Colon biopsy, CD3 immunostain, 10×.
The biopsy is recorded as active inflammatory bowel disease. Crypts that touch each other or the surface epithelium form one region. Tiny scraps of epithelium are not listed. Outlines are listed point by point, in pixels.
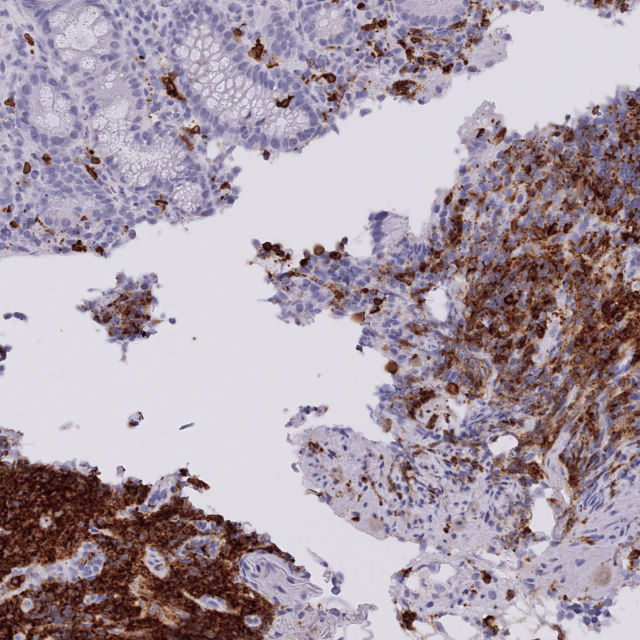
Epithelium makes up about 20% of the tissue, in 8 regions, 6 cut by the border.
Epithelium:
19,0 51,61 72,81 37,64 15,94 16,122 47,153 36,209 40,224 95,239 102,227 125,226 107,183 69,153 86,137 111,180 133,198 156,193 179,221 209,218 212,189 196,145 171,125 151,120 145,86 123,54 123,30 109,5
172,10 166,38 171,74 194,117 215,138 272,157 299,153 320,136 320,117 293,71 255,62 239,32 208,0 185,0
270,0 263,11 264,40 273,58 290,62 300,52 299,39 282,4
300,14 302,29 309,42 322,49 342,46 359,30 355,13 344,0 311,0
392,0 396,16 412,28 456,27 470,15 471,0
489,101 480,105 459,131 460,140 472,160 479,160 491,151 494,136 503,126 502,118 495,114 494,106
0,147 0,254 10,249 10,229 6,218 11,212 14,202 14,183 8,173 6,159
374,215 370,225 371,256 378,262 387,263 394,273 400,272 405,265 416,264 433,249 413,232 407,216 391,210 382,210